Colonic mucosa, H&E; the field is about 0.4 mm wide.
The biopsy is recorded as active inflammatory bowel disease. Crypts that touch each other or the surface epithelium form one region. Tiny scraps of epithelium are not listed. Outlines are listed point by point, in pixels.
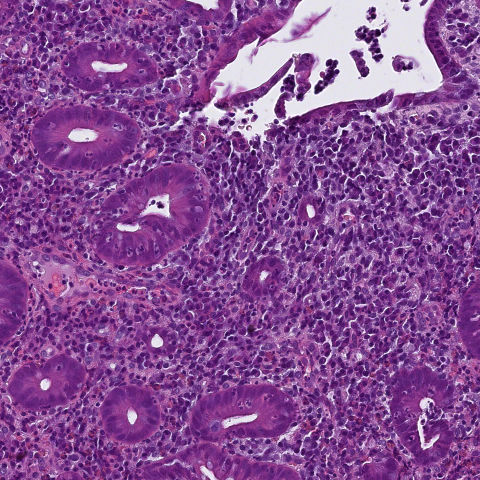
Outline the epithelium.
32,132 32,142 45,163 73,171 96,171 120,162 134,150 140,136 138,126 127,116 89,106 52,109
64,62 67,77 89,92 139,88 156,78 151,60 136,48 121,43 85,43
165,0 173,8 211,23 222,21 230,13 233,0 217,0 214,8 206,8 190,0
301,0 269,0 267,8 259,16 228,37 211,68 204,74 204,79 195,92 196,100 204,106 208,104 216,93 212,82 219,70 232,62 245,45 255,40 258,45 267,42 286,23
289,66 283,66 267,82 259,87 244,90 221,99 216,103 216,107 226,111 232,108 247,108 251,102 258,100 268,93 287,73
457,0 435,0 427,12 423,25 424,42 434,58 442,78 441,85 437,89 430,92 396,95 390,89 372,99 341,101 313,109 300,116 287,118 285,116 285,101 289,95 284,93 275,107 276,114 284,120 283,123 286,126 340,114 362,112 366,109 380,108 389,104 395,110 406,110 411,107 456,104 469,99 474,94 476,85 451,56 443,39 445,18 448,10
310,53 300,54 291,60 291,63 295,66 295,71 298,74 296,79 298,85 296,98 299,101 303,100 305,94 311,87 310,76 316,60
195,171 167,165 115,192 95,219 98,252 117,264 151,265 199,234 212,206
0,260 0,350 25,320 29,294 23,276
82,366 66,355 24,365 9,385 14,404 22,410 37,412 70,402 84,381
151,327 140,337 140,344 148,355 163,357 172,353 178,347 179,335 172,327
276,257 265,257 254,262 244,276 244,288 258,299 274,297 285,284 286,268
416,368 395,378 390,410 400,440 426,467 441,460 453,442 451,427 438,415 453,408 456,390 445,376
479,279 462,297 458,319 458,331 462,342 470,355 479,359
137,386 115,389 101,409 101,420 109,435 127,444 142,441 152,434 161,418 161,410 154,397
297,407 269,384 236,386 211,394 196,405 191,415 191,432 201,442 180,453 171,465 149,466 141,479 211,479 204,468 214,479 300,479 283,465 230,455 214,445 226,439 281,435 295,420
398,464 391,454 387,451 381,451 365,462 360,469 360,475 363,479 396,479 399,472
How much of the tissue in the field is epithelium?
About 25%.